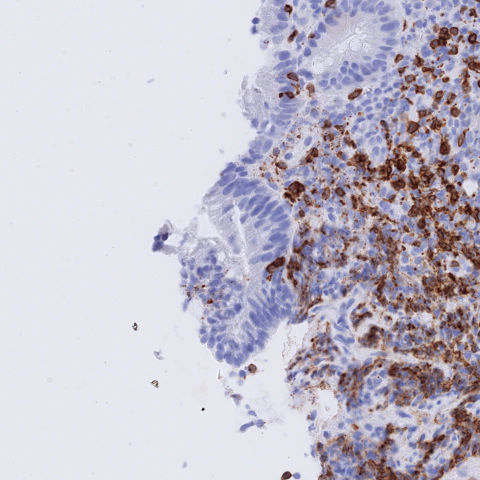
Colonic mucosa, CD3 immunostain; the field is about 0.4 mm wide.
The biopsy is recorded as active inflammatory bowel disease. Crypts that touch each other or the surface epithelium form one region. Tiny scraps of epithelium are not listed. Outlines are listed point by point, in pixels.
Epithelium:
(391, 0) (336, 1) (299, 52) (290, 48) (291, 0) (260, 0) (254, 22) (271, 62) (253, 85) (241, 85) (240, 100) (256, 136) (202, 198) (201, 209) (220, 236) (199, 237) (194, 226) (175, 246) (166, 243) (176, 233) (166, 223) (152, 245) (154, 252) (177, 256) (179, 285) (200, 301) (201, 340) (218, 362) (246, 365) (266, 349) (282, 322) (298, 320) (299, 298) (287, 279) (292, 212) (252, 168) (290, 130) (305, 92) (360, 89) (389, 69) (402, 31)
(472, 102) (462, 109) (459, 124) (465, 144) (474, 150) (479, 150) (479, 103)
Epithelium makes up about 30% of the tissue, in 2 regions, 2 cut by the border.